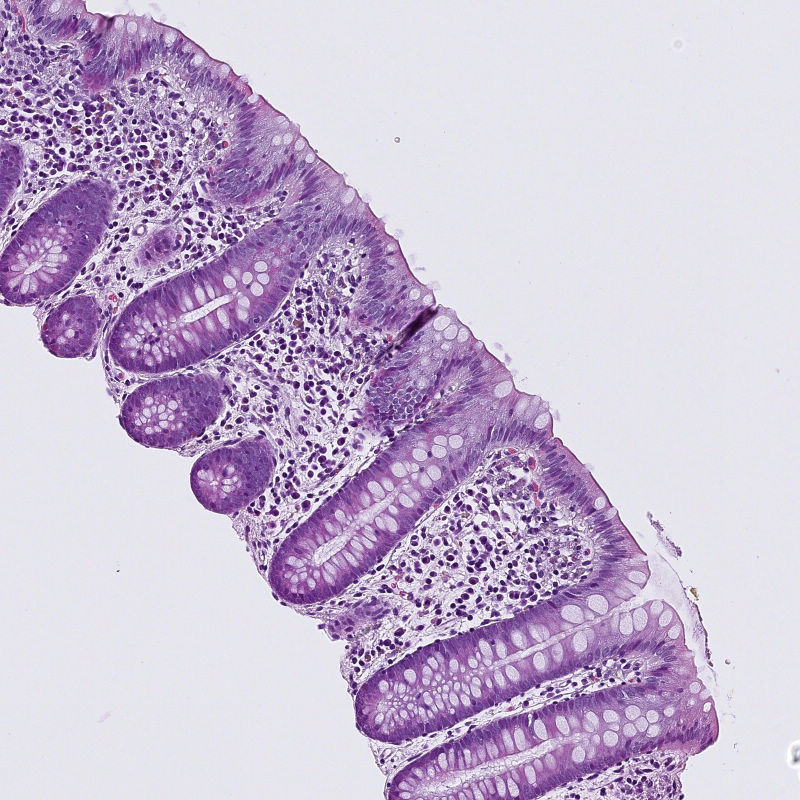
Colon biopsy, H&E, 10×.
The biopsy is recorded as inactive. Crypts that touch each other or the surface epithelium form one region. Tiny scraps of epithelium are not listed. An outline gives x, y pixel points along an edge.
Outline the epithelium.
21,0 37,36 80,49 81,81 102,91 150,67 164,68 231,122 231,149 209,180 218,202 243,207 276,188 289,190 273,222 137,297 109,337 116,363 154,375 211,358 262,326 327,244 360,253 358,324 396,335 388,366 365,392 360,422 372,433 406,427 280,546 269,568 279,596 305,606 342,595 495,449 529,451 545,489 594,543 586,580 379,670 355,697 356,722 366,736 397,745 603,660 643,656 643,679 471,730 402,769 387,799 538,799 631,758 698,754 713,745 720,729 715,703 697,676 678,614 667,603 655,613 651,601 624,608 651,577 647,553 554,435 550,406 520,391 456,311 437,302 359,195 343,198 342,175 229,65 177,28 91,12 83,0
111,189 80,180 29,217 0,258 6,299 28,306 74,280 101,242 113,206
13,143 0,144 0,219 19,183 25,159 21,148
171,229 166,228 157,231 150,237 147,245 139,253 139,260 145,266 150,264 149,255 151,253 158,252 168,257 171,251 176,248 176,237
90,296 69,298 47,318 42,328 42,339 54,355 72,359 85,354 92,346 98,328 99,306
220,381 200,374 147,383 127,399 120,422 130,437 148,447 171,449 187,443 222,413 225,404
270,444 250,439 203,455 190,474 190,487 200,504 209,511 226,515 252,501 267,486 274,471 275,457
389,605 380,597 371,597 360,601 338,617 331,619 327,625 327,633 333,640 341,640 386,615 390,609
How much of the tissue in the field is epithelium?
About 55%.